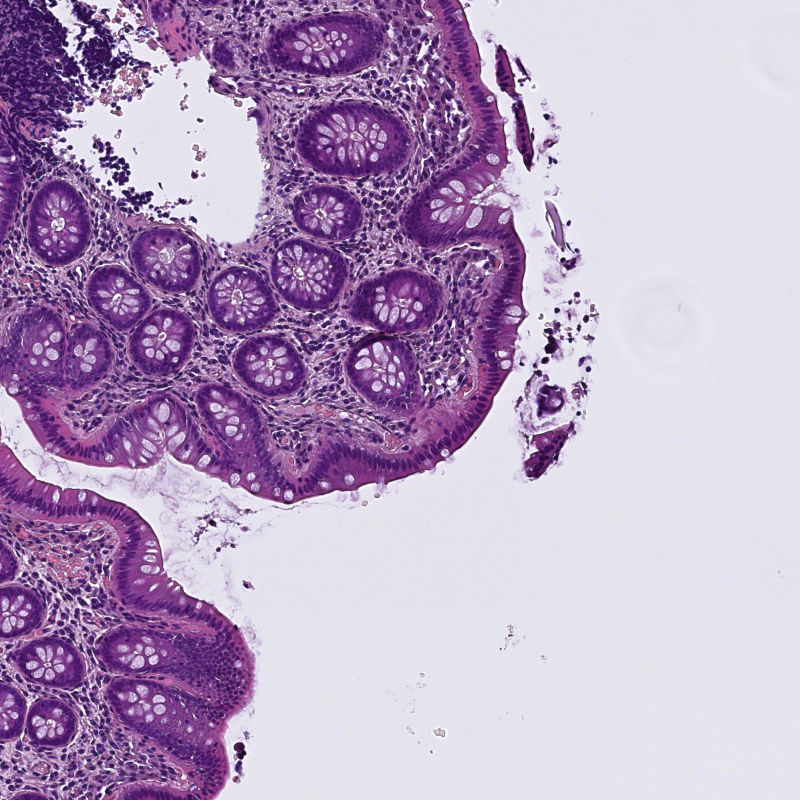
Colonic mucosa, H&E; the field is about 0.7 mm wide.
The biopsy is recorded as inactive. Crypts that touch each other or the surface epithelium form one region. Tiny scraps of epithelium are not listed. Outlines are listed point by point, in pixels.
Epithelium makes up about 45% of the tissue, in 22 regions, 6 cut by the border.
Epithelium:
0,124 0,249 13,221 24,186 20,158
459,0 424,0 439,34 442,58 459,85 472,129 464,153 412,200 402,222 407,235 425,247 443,249 482,242 496,252 497,270 475,329 477,376 471,392 431,413 419,439 408,448 388,451 332,434 319,442 305,469 276,448 258,409 221,384 206,385 196,397 212,439 203,435 184,405 168,394 136,404 96,433 83,436 63,419 61,406 95,386 109,371 114,358 110,342 88,323 70,326 50,308 35,307 20,313 0,334 0,384 17,402 46,452 88,466 134,471 151,468 170,455 234,488 291,505 431,471 471,438 516,365 518,329 527,317 522,294 527,257 513,212 487,202 486,190 501,177 509,160 507,122 498,98 481,78 479,48
220,39 216,41 213,45 212,49 213,58 220,65 230,68 235,64 233,50 225,40
387,36 379,22 364,14 327,13 278,27 266,40 266,53 272,64 286,71 342,77 372,64
300,126 297,149 301,157 330,175 357,178 390,172 404,164 412,151 412,137 402,121 368,102 327,103
497,45 495,55 496,80 500,88 517,101 512,106 514,115 514,141 524,162 529,167 535,153 533,145 534,137 530,130 522,102 518,98 515,74 509,57 502,47
56,180 46,184 32,204 28,240 42,261 60,267 85,251 92,225 81,194 71,185
143,232 131,249 131,259 139,273 149,283 170,294 192,289 202,269 201,256 194,240 182,231 169,227 155,227
285,242 273,255 270,264 272,281 282,298 296,308 308,311 322,310 340,297 348,277 345,259 334,250 303,239
296,197 293,219 302,231 315,238 337,242 351,237 362,224 360,204 338,186 315,185
99,270 88,283 88,300 106,322 123,332 133,330 129,354 134,363 155,377 179,370 188,360 196,336 189,317 175,309 153,308 146,288 122,267
210,285 207,293 210,313 220,327 231,333 250,332 264,327 274,320 278,312 275,298 265,279 248,268 230,267
241,346 234,357 234,369 243,383 256,393 279,399 294,394 304,384 307,370 301,356 287,340 277,335 251,338
361,339 346,360 346,373 354,387 374,407 395,418 418,413 424,397 411,349 389,336
444,295 439,284 429,276 411,269 400,269 361,285 349,305 349,314 359,323 405,334 433,323 443,305
0,422 0,502 32,520 109,526 118,537 111,587 120,600 186,625 165,631 123,626 101,641 104,662 128,675 107,689 112,711 184,775 176,787 136,784 116,799 215,799 230,772 228,722 254,691 256,661 241,632 167,574 159,540 136,510 89,489 38,479 2,440
572,421 568,425 539,434 533,439 534,451 525,463 528,476 538,478 550,466 565,445 569,433 575,433
555,384 543,384 539,388 535,400 539,416 543,413 551,414 560,409 564,403 562,396 564,390
32,591 19,586 0,588 0,640 8,641 24,636 40,626 44,618 44,607
0,540 0,583 16,574 19,564 11,549
17,652 17,668 36,685 71,689 81,683 86,671 76,648 56,636 37,638
0,682 0,741 14,740 24,732 35,745 56,749 75,735 78,719 65,702 48,698 28,709 17,689